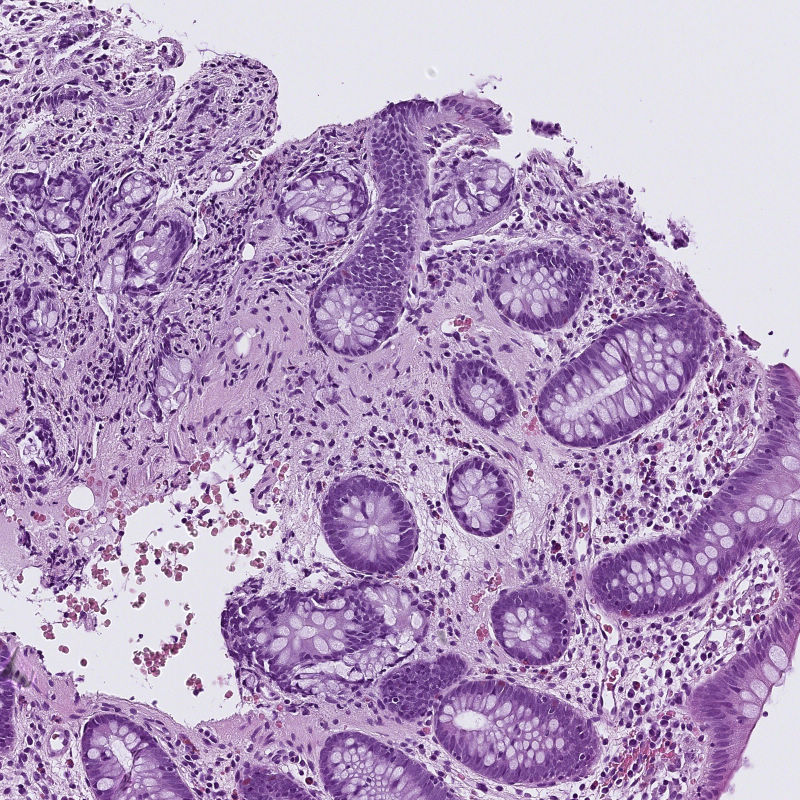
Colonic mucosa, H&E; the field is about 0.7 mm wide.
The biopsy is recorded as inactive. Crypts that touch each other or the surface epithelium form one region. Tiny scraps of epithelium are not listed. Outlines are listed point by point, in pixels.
Epithelium:
89,95 76,88 60,86 41,98 34,105 34,108 38,112 56,113 66,104 82,104 88,100
96,24 93,22 88,24 81,23 67,29 65,33 59,36 60,41 58,48 63,49 79,40 85,40 86,37 97,31
490,100 447,96 402,101 368,125 377,208 355,252 325,281 309,307 310,328 329,351 351,358 374,352 403,309 428,182 418,131 433,123 458,123 480,134 504,134 508,125
11,178 10,189 13,196 30,203 45,229 61,236 74,233 78,229 90,188 80,177 63,172 56,177 46,178 41,174 28,172 16,173
186,220 168,215 132,228 107,251 95,273 101,280 109,279 109,291 121,300 158,291 188,250 193,229
153,177 141,170 126,175 105,207 106,221 114,224 152,202 158,190
312,172 288,186 278,201 277,215 333,244 348,235 370,199 361,184 335,170
510,167 494,158 483,159 471,167 469,176 461,179 449,197 437,204 427,220 430,227 459,240 498,220 511,202 516,185
594,264 563,243 533,245 490,270 487,294 505,321 541,334 563,327 577,313 594,281
28,288 18,299 20,320 29,338 42,340 57,331 64,310 54,291 47,288
179,322 169,329 148,364 148,395 155,420 160,425 178,411 192,385 188,345
459,361 453,370 451,389 461,411 472,422 490,431 510,425 520,410 511,382 484,361
691,284 661,313 607,330 548,382 535,407 548,435 593,450 650,425 678,400 708,342
784,362 766,372 754,447 685,531 604,558 586,582 607,613 648,620 702,600 755,550 769,549 780,564 782,596 768,623 689,700 707,753 688,799 720,799 799,637 799,376
35,415 18,439 16,449 22,465 39,473 49,469 57,454 57,440 51,422 40,415
332,487 320,522 327,544 343,564 363,573 393,575 412,560 418,523 399,490 366,476
473,458 465,461 449,478 446,499 465,531 487,539 503,532 512,521 514,492 495,463
0,639 0,754 5,754 11,750 17,737 14,725 15,662 10,648
235,617 236,635 267,664 284,692 334,701 380,680 387,708 406,721 422,716 466,667 461,656 448,653 390,669 431,628 428,608 398,582 364,580 327,591 271,593
555,587 519,589 504,595 491,611 499,645 509,656 531,667 557,661 571,638 573,619 566,599
86,724 80,757 96,799 195,799 175,764 143,727 111,713 100,713
239,786 242,799 316,799 284,774 264,765 247,764
319,754 320,776 334,799 464,799 415,760 364,733 336,733
434,714 441,746 468,769 504,784 577,781 603,751 594,726 572,706 499,679 463,682; excluding 456,717 464,712 474,712 483,716 486,722 480,728 466,729 456,723
Epithelium makes up about 35% of the tissue, in 24 regions, 5 cut by the border.